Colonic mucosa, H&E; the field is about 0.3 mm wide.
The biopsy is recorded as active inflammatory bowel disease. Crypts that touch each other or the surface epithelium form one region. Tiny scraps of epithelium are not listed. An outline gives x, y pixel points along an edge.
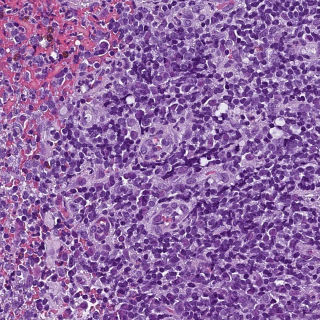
There is no epithelium in this field.